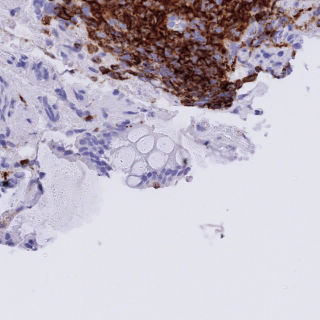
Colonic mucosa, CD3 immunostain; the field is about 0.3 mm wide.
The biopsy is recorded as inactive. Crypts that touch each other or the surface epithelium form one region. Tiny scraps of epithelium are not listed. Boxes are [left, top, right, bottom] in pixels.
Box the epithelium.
[48, 111, 192, 190]
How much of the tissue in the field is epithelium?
About 10%.